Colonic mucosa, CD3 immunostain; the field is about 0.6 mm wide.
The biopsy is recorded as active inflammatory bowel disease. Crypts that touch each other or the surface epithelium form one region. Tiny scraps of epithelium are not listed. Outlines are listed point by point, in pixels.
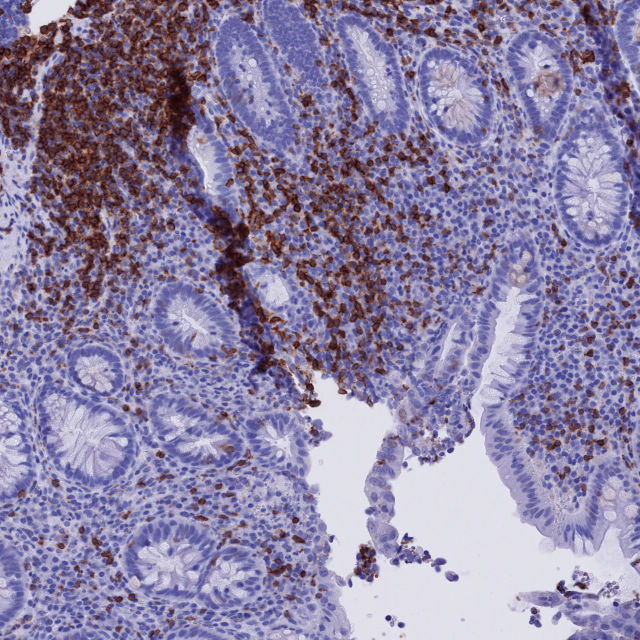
Epithelium makes up about 30% of the tissue, in 20 regions, 8 cut by the border.
Epithelium:
(186, 103) (173, 120) (169, 150) (196, 215) (215, 226) (231, 225) (238, 190) (229, 156) (210, 121) (197, 106)
(230, 18) (220, 28) (216, 47) (226, 95) (255, 134) (286, 153) (299, 139) (295, 115) (253, 29) (241, 17)
(270, 2) (265, 11) (266, 22) (299, 79) (311, 90) (325, 88) (322, 53) (309, 22) (290, 2)
(343, 17) (337, 33) (368, 113) (384, 131) (401, 134) (410, 121) (410, 103) (395, 51) (367, 21)
(433, 49) (423, 57) (418, 69) (421, 100) (428, 117) (456, 144) (474, 145) (485, 140) (495, 121) (494, 96) (486, 78) (458, 53)
(527, 31) (510, 44) (507, 64) (531, 128) (540, 138) (552, 140) (559, 135) (568, 111) (572, 69) (556, 40)
(584, 109) (571, 121) (558, 150) (555, 197) (563, 224) (586, 245) (604, 246) (617, 238) (624, 223) (630, 168) (604, 116)
(631, 0) (624, 3) (617, 23) (619, 46) (629, 62) (639, 88) (639, 0)
(512, 239) (503, 246) (480, 307) (472, 312) (457, 305) (437, 329) (422, 372) (383, 436) (364, 480) (367, 532) (393, 566) (400, 552) (399, 531) (391, 522) (396, 516) (392, 482) (406, 461) (404, 439) (417, 410) (440, 390) (454, 386) (467, 395) (481, 394) (480, 430) (486, 453) (521, 520) (555, 548) (582, 555) (599, 551) (613, 532) (639, 577) (639, 488) (630, 473) (613, 458) (598, 456) (588, 471) (588, 497) (582, 510) (566, 513) (554, 502) (510, 420) (508, 401) (533, 364) (544, 306) (535, 245) (526, 237)
(70, 353) (66, 362) (68, 373) (82, 391) (98, 397) (109, 397) (124, 384) (125, 371) (113, 352) (101, 346) (88, 346)
(165, 288) (154, 306) (153, 322) (170, 349) (187, 359) (230, 360) (236, 350) (237, 327) (219, 304) (189, 283)
(0, 385) (0, 504) (23, 496) (35, 478) (36, 466) (27, 433) (27, 416) (19, 394)
(44, 385) (35, 404) (40, 436) (57, 470) (87, 488) (115, 483) (135, 461) (136, 440) (125, 419) (65, 386)
(152, 401) (149, 416) (167, 452) (187, 466) (218, 469) (242, 452) (243, 442) (229, 425) (185, 397) (164, 393)
(252, 418) (246, 426) (246, 436) (258, 464) (291, 481) (304, 482) (311, 469) (312, 446) (305, 428) (282, 412)
(0, 537) (0, 631) (19, 615) (26, 601) (26, 576) (19, 554)
(124, 555) (128, 575) (147, 594) (195, 599) (214, 609) (250, 601) (263, 574) (246, 550) (224, 545) (205, 527) (180, 520) (144, 526)
(163, 639) (231, 639) (198, 627) (184, 628)
(343, 578) (327, 567) (317, 567) (312, 594) (317, 615) (302, 626) (277, 623) (268, 629) (266, 639) (352, 639) (351, 624) (340, 602)
(524, 597) (534, 605) (558, 606) (551, 619) (554, 624) (564, 615) (583, 627) (568, 639) (639, 639) (639, 606) (632, 599) (624, 605) (579, 601) (554, 591) (531, 591)